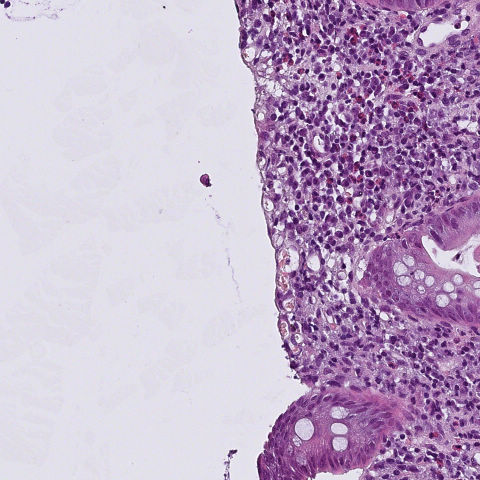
Colonic mucosa, H&E; the field is about 0.4 mm wide.
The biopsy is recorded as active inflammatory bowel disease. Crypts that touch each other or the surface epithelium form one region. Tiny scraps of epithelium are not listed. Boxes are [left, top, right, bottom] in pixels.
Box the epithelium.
[360, 0, 445, 11]
[358, 194, 479, 327]
[257, 387, 401, 479]
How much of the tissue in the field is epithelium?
About 20%.